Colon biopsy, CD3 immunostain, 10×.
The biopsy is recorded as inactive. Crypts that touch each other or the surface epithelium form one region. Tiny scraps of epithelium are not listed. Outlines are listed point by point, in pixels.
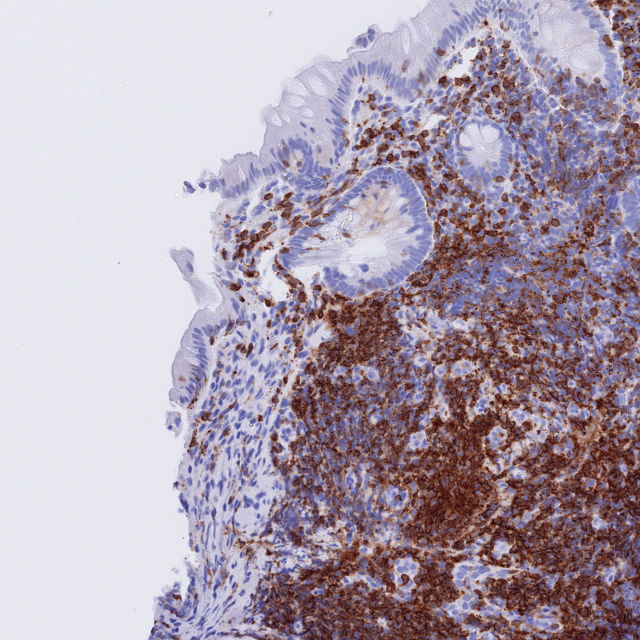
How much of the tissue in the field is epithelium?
About 20%.
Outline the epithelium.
615,45 593,0 430,0 392,31 371,25 345,58 302,69 264,113 258,152 223,159 216,174 204,171 197,184 228,202 282,176 299,191 321,189 348,147 349,110 361,87 375,84 416,99 452,51 494,27 512,38 551,93 596,114 623,94
469,118 454,132 451,160 460,174 472,183 500,185 507,179 514,161 512,139 493,119
173,249 171,256 183,278 190,284 195,302 203,306 193,314 182,335 170,371 172,386 168,393 169,401 188,410 196,404 207,385 213,346 220,337 238,328 245,315 245,305 215,272 210,272 221,295 219,304 212,311 209,306 217,301 217,296 210,287 193,276 193,253 188,249
412,180 391,167 367,173 288,240 274,262 277,277 294,284 296,268 317,265 324,285 348,299 405,280 432,244 432,225; excluding 392,226 392,232 385,243 387,252 384,255 368,258 356,264 349,262 347,264 350,274 340,268 343,263 342,255 357,239 365,235 376,235 387,225
639,178 622,196 625,223 639,240